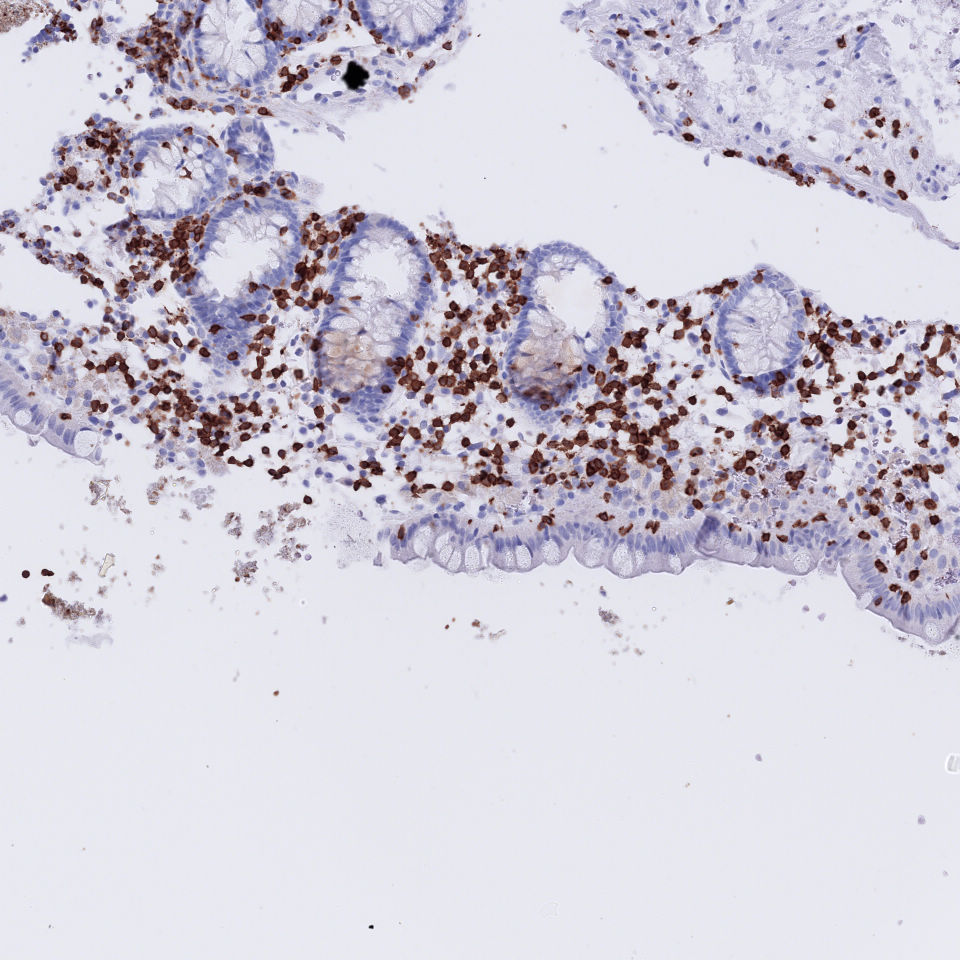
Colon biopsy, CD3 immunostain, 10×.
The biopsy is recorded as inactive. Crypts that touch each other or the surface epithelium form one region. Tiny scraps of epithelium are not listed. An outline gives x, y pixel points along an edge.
Epithelium:
(264, 122) (251, 117) (233, 120) (224, 134) (224, 150) (210, 135) (188, 123) (171, 122) (146, 129) (134, 151) (132, 178) (135, 181) (144, 177) (146, 163) (150, 161) (173, 171) (182, 181) (189, 179) (195, 186) (188, 192) (191, 205) (184, 208) (169, 194) (177, 194) (178, 185) (159, 182) (152, 190) (151, 207) (137, 209) (135, 217) (169, 224) (203, 213) (226, 191) (231, 165) (249, 177) (270, 173) (276, 155)
(194, 63) (207, 83) (232, 94) (249, 93) (270, 83) (293, 49) (327, 39) (337, 26) (343, 2) (299, 0) (294, 5) (295, 14) (287, 16) (284, 9) (289, 0) (244, 0) (256, 14) (248, 25) (249, 33) (257, 30) (260, 36) (250, 40) (248, 35) (227, 60) (229, 40) (223, 18) (234, 21) (239, 14) (232, 10) (232, 0) (199, 0) (191, 37)
(355, 0) (360, 22) (378, 43) (407, 51) (428, 47) (449, 33) (461, 2)
(277, 197) (226, 201) (205, 224) (190, 266) (175, 281) (174, 290) (206, 330) (229, 373) (248, 358) (262, 311) (299, 274) (308, 247) (300, 212); excluding (275, 240) (278, 246) (272, 252) (276, 266) (266, 264) (256, 278) (250, 274) (233, 296) (221, 297) (215, 287) (208, 288) (210, 281) (201, 265) (211, 253) (217, 253) (214, 244) (224, 244) (233, 227) (247, 238)
(370, 214) (340, 248) (311, 349) (316, 375) (338, 403) (377, 423) (438, 294) (424, 244) (396, 219); excluding (400, 247) (403, 250) (401, 255) (410, 259) (413, 272) (408, 278) (410, 286) (408, 295) (405, 297) (385, 296) (382, 283) (375, 282) (373, 285) (377, 293) (368, 304) (368, 309) (365, 310) (365, 300) (361, 293) (346, 292) (353, 289) (354, 285) (362, 280) (356, 273) (360, 267) (355, 265) (354, 261) (361, 261) (365, 254) (370, 254) (372, 244) (380, 246) (388, 243)
(564, 241) (538, 247) (519, 274) (522, 301) (505, 355) (512, 395) (545, 434) (570, 424) (566, 405) (620, 342) (628, 314) (621, 287) (601, 263); excluding (539, 277) (550, 276) (560, 281) (565, 273) (572, 273) (578, 264) (600, 275) (604, 293) (601, 301) (603, 325) (595, 331) (585, 331) (582, 335) (563, 329) (554, 320) (546, 298) (539, 292)
(0, 355) (0, 415) (28, 436) (42, 439) (72, 458) (98, 462) (102, 452) (99, 429) (50, 410)
(761, 268) (725, 295) (717, 337) (736, 383) (758, 396) (775, 396) (800, 364) (807, 343) (806, 308) (789, 277)
(376, 535) (377, 541) (388, 543) (391, 559) (402, 564) (428, 561) (452, 575) (470, 572) (466, 559) (470, 552) (477, 556) (477, 573) (491, 568) (528, 573) (542, 564) (558, 566) (571, 554) (588, 569) (603, 567) (624, 579) (648, 573) (679, 575) (695, 562) (773, 568) (801, 577) (815, 570) (836, 576) (839, 567) (857, 602) (895, 629) (930, 646) (959, 636) (959, 582) (946, 592) (915, 597) (892, 581) (867, 535) (837, 520) (816, 519) (771, 534) (715, 514) (697, 523) (640, 531) (572, 515) (506, 530) (434, 512) (385, 527)
Epithelium makes up about 25% of the tissue, in 9 regions, 4 cut by the border.